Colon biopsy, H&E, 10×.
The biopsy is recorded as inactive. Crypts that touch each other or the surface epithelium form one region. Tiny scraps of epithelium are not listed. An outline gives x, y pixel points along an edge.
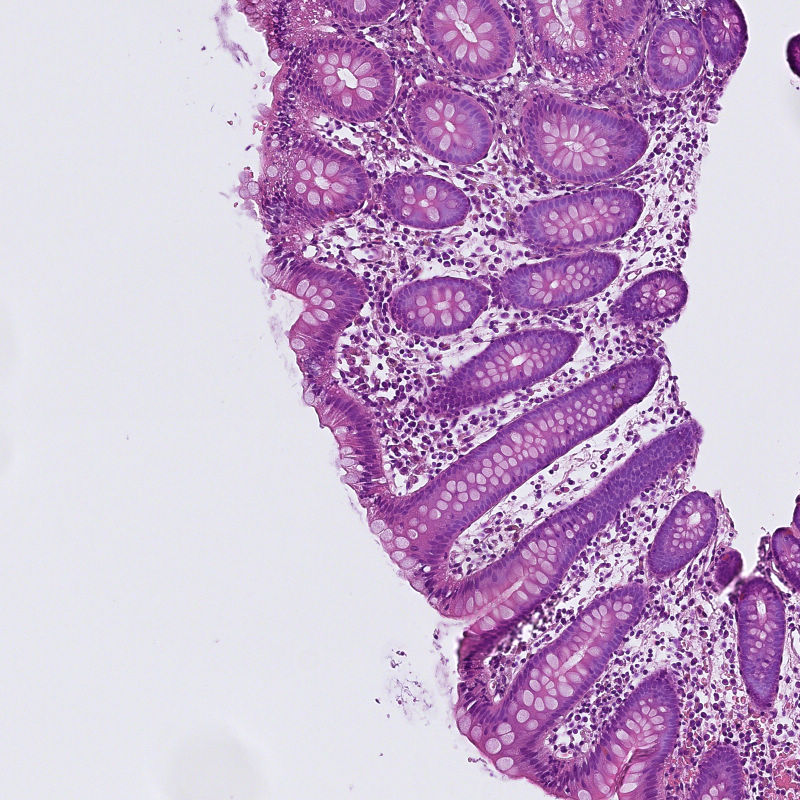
Epithelium:
238,0 238,10 264,34 279,66 270,88 272,103 264,114 263,163 254,196 269,235 266,278 303,303 289,343 303,374 303,395 349,462 344,481 369,521 391,534 382,542 411,586 441,617 471,622 460,641 457,700 451,706 458,729 500,773 525,779 556,798 666,799 664,769 680,734 681,704 674,679 664,671 637,687 587,753 559,758 547,746 548,734 599,680 640,621 648,597 642,586 617,586 580,610 553,642 530,658 499,701 490,694 486,660 506,636 541,610 598,533 644,490 692,457 701,428 684,424 656,437 497,561 468,577 450,576 449,555 457,539 533,476 642,402 660,377 660,363 642,357 614,366 515,419 419,490 396,494 371,415 333,377 338,340 363,308 365,287 348,273 307,258 298,240 358,210 370,187 361,163 326,143 317,120 374,120 389,107 396,86 393,69 379,49 308,27 326,19 373,25 401,0
423,86 408,108 409,129 417,145 442,162 458,167 482,160 495,134 484,110 453,88 436,84
432,0 421,19 421,31 447,65 479,80 497,77 511,66 515,37 495,0
523,106 520,124 526,150 539,169 565,184 613,178 639,161 650,143 638,123 545,88
533,50 558,74 593,79 614,71 650,0 524,0
735,0 708,0 698,22 674,17 655,30 647,66 657,88 667,92 685,88 697,78 707,55 717,65 734,64 742,58 748,27
385,185 381,196 385,208 408,227 434,231 461,225 471,208 463,191 444,178 398,174
641,197 629,189 598,187 534,202 521,216 522,230 534,244 561,255 511,270 502,284 507,299 518,308 545,312 607,289 620,273 620,259 609,252 572,251 627,234 643,212
390,302 391,316 405,330 441,338 470,328 487,308 489,294 474,279 434,276 404,286
579,340 558,328 524,329 497,337 432,389 427,408 445,418 528,388 567,364
682,275 676,271 658,270 636,281 616,303 615,313 619,321 627,326 664,321 679,314 689,295 689,287
701,491 687,494 660,526 647,557 647,567 653,576 663,579 679,572 711,543 719,516 713,499
799,504 793,513 791,525 779,529 773,535 769,548 776,568 799,593
736,551 731,551 726,554 719,563 716,579 723,586 730,583 742,569 743,561
753,576 737,588 739,666 752,703 766,710 773,706 780,686 787,609 781,592 771,581
738,754 729,746 709,751 700,761 686,799 746,799 747,783
Epithelium makes up about 55% of the tissue, in 16 regions, 6 cut by the border.